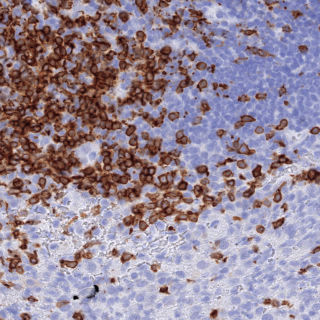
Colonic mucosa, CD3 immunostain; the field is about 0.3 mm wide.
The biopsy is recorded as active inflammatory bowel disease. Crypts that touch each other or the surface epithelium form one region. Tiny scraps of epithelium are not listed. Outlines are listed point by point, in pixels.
There is no epithelium in this field.